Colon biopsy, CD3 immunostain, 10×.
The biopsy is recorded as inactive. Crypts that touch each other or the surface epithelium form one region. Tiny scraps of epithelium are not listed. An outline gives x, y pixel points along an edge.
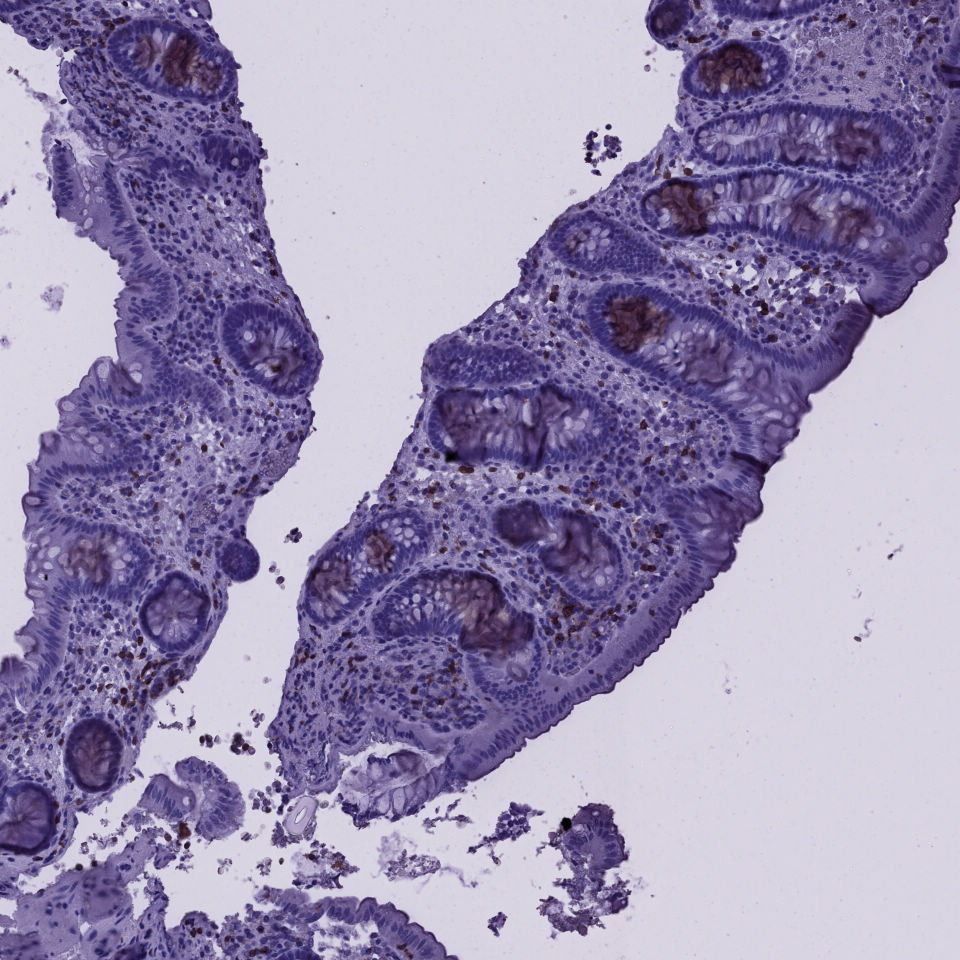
Epithelium:
(81, 107) (72, 109) (66, 120) (92, 154) (82, 164) (68, 138) (55, 143) (53, 198) (59, 213) (85, 236) (107, 245) (123, 281) (116, 302) (118, 359) (99, 358) (58, 403) (59, 423) (28, 468) (28, 490) (21, 504) (32, 615) (19, 632) (23, 656) (8, 657) (0, 665) (0, 714) (32, 701) (58, 670) (77, 600) (127, 601) (151, 572) (150, 554) (127, 528) (89, 522) (60, 509) (57, 495) (67, 480) (110, 477) (141, 463) (138, 441) (106, 423) (97, 408) (132, 410) (170, 400) (186, 402) (215, 422) (225, 413) (221, 391) (200, 373) (178, 365) (146, 332) (172, 317) (176, 285) (136, 223) (119, 178) (129, 172) (206, 195) (217, 194) (221, 184) (210, 170) (180, 153) (117, 140)
(0, 13) (13, 13) (56, 0) (0, 0)
(112, 34) (109, 53) (117, 67) (162, 97) (209, 104) (235, 87) (236, 64) (228, 51) (180, 24) (137, 19)
(959, 19) (938, 74) (950, 97) (931, 183) (910, 212) (885, 208) (843, 181) (771, 168) (672, 178) (641, 199) (643, 220) (661, 235) (750, 233) (859, 262) (870, 280) (813, 342) (795, 348) (763, 345) (712, 309) (655, 286) (615, 283) (589, 294) (584, 319) (593, 340) (615, 360) (724, 415) (735, 434) (730, 459) (714, 482) (695, 489) (672, 487) (657, 475) (641, 485) (675, 525) (682, 558) (656, 595) (623, 623) (623, 636) (611, 637) (577, 675) (562, 676) (547, 664) (532, 617) (486, 573) (426, 571) (385, 597) (372, 616) (375, 633) (386, 639) (455, 637) (472, 685) (489, 707) (485, 724) (473, 733) (442, 736) (373, 707) (361, 727) (368, 740) (409, 744) (441, 762) (428, 765) (409, 751) (369, 757) (337, 798) (356, 828) (381, 819) (395, 823) (442, 794) (463, 792) (577, 705) (611, 693) (731, 568) (735, 543) (763, 512) (766, 475) (796, 436) (810, 396) (847, 366) (871, 318) (895, 311) (949, 257) (946, 242) (959, 203)
(691, 0) (665, 0) (657, 5) (648, 18) (651, 33) (659, 39) (675, 37) (693, 18)
(791, 60) (780, 46) (764, 40) (733, 40) (695, 57) (684, 70) (682, 85) (700, 99) (742, 100) (782, 83)
(693, 137) (696, 154) (718, 167) (775, 161) (856, 174) (897, 168) (915, 148) (912, 135) (886, 114) (794, 102) (712, 119)
(716, 11) (738, 19) (776, 22) (810, 13) (835, 0) (711, 0)
(200, 143) (202, 157) (215, 167) (230, 173) (241, 174) (247, 172) (252, 165) (252, 154) (245, 145) (238, 141) (215, 136) (206, 138)
(546, 235) (553, 255) (589, 274) (654, 276) (667, 266) (667, 258) (643, 237) (595, 211) (561, 216)
(231, 308) (223, 320) (221, 340) (253, 384) (277, 397) (292, 398) (316, 381) (318, 349) (293, 317) (256, 301)
(428, 352) (426, 369) (450, 388) (434, 401) (427, 435) (435, 449) (455, 462) (499, 461) (537, 471) (549, 464) (592, 461) (618, 439) (617, 419) (582, 389) (546, 383) (538, 388) (481, 390) (484, 385) (519, 384) (536, 373) (536, 362) (519, 349) (474, 346) (447, 337)
(420, 511) (409, 507) (383, 510) (352, 534) (330, 544) (304, 584) (300, 607) (319, 626) (341, 623) (397, 574) (427, 555) (432, 530)
(490, 514) (491, 530) (512, 547) (534, 554) (549, 573) (583, 601) (607, 603) (624, 591) (625, 563) (621, 552) (590, 514) (573, 511) (555, 501) (532, 499) (501, 506)
(173, 572) (160, 580) (145, 599) (140, 622) (145, 635) (160, 651) (183, 653) (205, 635) (210, 599) (188, 575)
(222, 543) (214, 551) (214, 560) (219, 569) (235, 582) (244, 583) (252, 579) (261, 567) (256, 549) (242, 539) (232, 539)
(0, 760) (0, 851) (41, 849) (57, 828) (56, 803) (44, 787) (19, 780)
(89, 718) (69, 733) (64, 748) (64, 764) (79, 787) (90, 792) (102, 792) (112, 787) (119, 775) (123, 743) (110, 724) (99, 718)
(150, 780) (140, 805) (168, 821) (186, 826) (192, 823) (195, 834) (203, 838) (223, 838) (243, 819) (242, 794) (220, 768) (190, 758) (174, 769) (176, 781) (165, 774)
(270, 897) (286, 917) (302, 927) (315, 924) (322, 918) (352, 926) (374, 926) (408, 959) (458, 959) (448, 954) (442, 944) (405, 912) (390, 903) (380, 903) (370, 897) (326, 897) (313, 901) (295, 890) (285, 890)
(592, 805) (569, 821) (564, 844) (573, 856) (586, 864) (590, 873) (602, 875) (620, 864) (625, 855) (625, 841) (608, 809)
Epithelium makes up about 45% of the tissue, in 21 regions, 7 cut by the border.